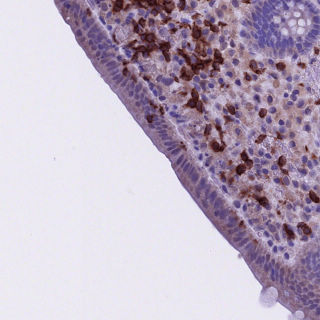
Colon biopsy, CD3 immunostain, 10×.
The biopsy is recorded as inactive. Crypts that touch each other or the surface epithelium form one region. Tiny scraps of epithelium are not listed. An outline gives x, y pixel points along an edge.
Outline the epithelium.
52,0 105,83 167,159 197,207 251,271 261,287 263,302 272,306 279,304 301,319 319,319 319,230 315,239 292,261 285,261 270,251 220,193 180,138 164,108 130,68 82,0
236,23 241,39 271,58 301,57 319,43 319,9 310,0 258,0
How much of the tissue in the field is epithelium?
About 35%.